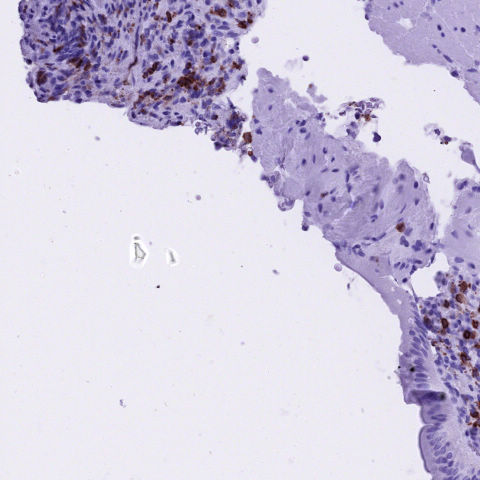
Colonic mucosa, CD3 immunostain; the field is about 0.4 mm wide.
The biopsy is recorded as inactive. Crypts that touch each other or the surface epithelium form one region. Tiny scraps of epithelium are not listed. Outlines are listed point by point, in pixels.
Epithelium:
(336, 248) (336, 259) (378, 292) (398, 318) (401, 337) (396, 375) (405, 401) (419, 408) (422, 425) (417, 447) (430, 479) (479, 479) (479, 461) (464, 445) (451, 403) (437, 387) (432, 346) (416, 304) (393, 278) (382, 256) (358, 248)
Epithelium makes up about 10% of the tissue, in 1 region, 1 cut by the border.